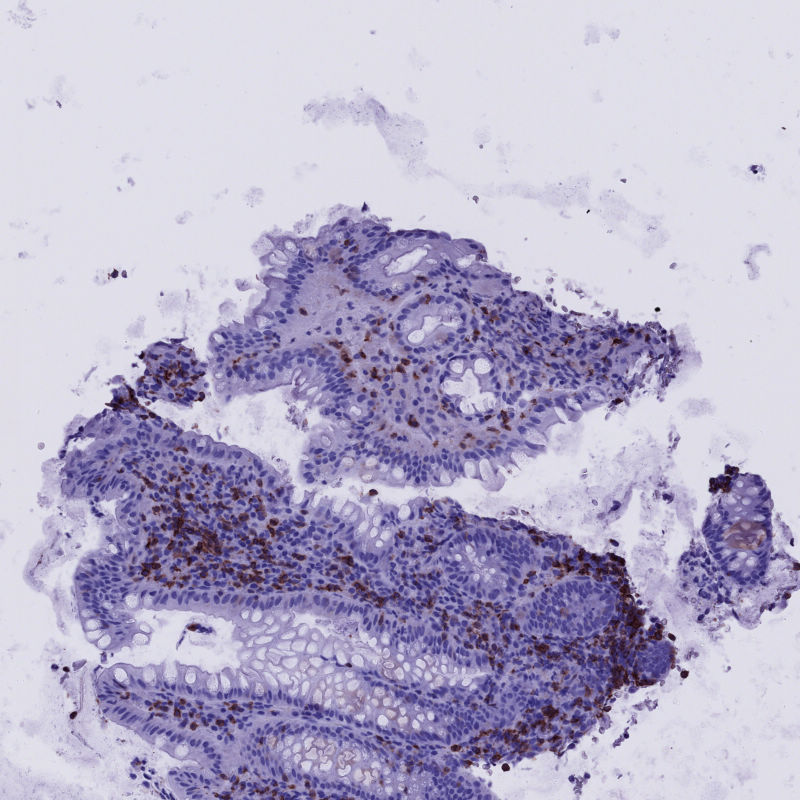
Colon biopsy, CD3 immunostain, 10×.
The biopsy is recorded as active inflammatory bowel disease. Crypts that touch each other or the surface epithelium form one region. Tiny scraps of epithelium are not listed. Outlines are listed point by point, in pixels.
Epithelium makes up about 50% of the tissue, in 7 regions, 1 cut by the border.
Epithelium:
(483, 243) (429, 228) (393, 229) (353, 208) (314, 235) (260, 235) (257, 292) (241, 319) (209, 334) (206, 363) (225, 406) (278, 390) (317, 413) (294, 476) (198, 429) (170, 432) (110, 410) (81, 427) (84, 444) (59, 465) (61, 497) (85, 503) (99, 521) (97, 546) (80, 559) (70, 590) (83, 637) (106, 663) (91, 676) (91, 694) (103, 719) (172, 762) (165, 781) (177, 799) (217, 799) (202, 788) (226, 787) (230, 771) (243, 766) (357, 799) (499, 799) (463, 768) (345, 729) (266, 721) (225, 743) (122, 697) (133, 691) (275, 703) (445, 747) (516, 721) (519, 684) (503, 684) (500, 659) (422, 622) (317, 591) (260, 596) (131, 580) (151, 503) (118, 466) (120, 456) (152, 446) (233, 465) (285, 508) (331, 530) (361, 563) (391, 562) (426, 507) (419, 498) (383, 500) (381, 487) (423, 492) (470, 479) (497, 493) (521, 460) (548, 452) (556, 427) (578, 425) (611, 399) (596, 385) (546, 392) (509, 430) (458, 444) (426, 442) (388, 424) (346, 353) (309, 338) (284, 346) (331, 292) (364, 306) (395, 305) (447, 279) (471, 286) (503, 280); excluding (115, 657) (126, 650) (145, 646) (151, 641) (155, 631) (140, 617) (145, 611) (153, 614) (204, 615) (222, 620) (229, 625) (230, 640) (238, 646) (235, 651) (237, 664) (230, 664) (216, 671) (175, 660) (171, 665) (165, 660) (159, 663) (136, 664) (125, 660) (116, 661)
(463, 305) (448, 295) (419, 297) (398, 314) (392, 324) (392, 341) (404, 354) (432, 355) (451, 346) (469, 328) (469, 315)
(485, 351) (450, 357) (439, 376) (441, 407) (465, 422) (486, 420) (499, 409) (504, 398) (501, 366)
(733, 472) (715, 482) (702, 532) (726, 576) (754, 589) (765, 584) (774, 561) (773, 502) (762, 479)
(441, 549) (443, 574) (472, 596) (489, 600) (508, 597) (541, 560) (540, 551) (524, 536) (488, 528) (455, 536)
(616, 600) (611, 592) (591, 580) (567, 580) (550, 586) (526, 604) (522, 620) (534, 633) (591, 633) (611, 619)
(667, 641) (652, 639) (637, 648) (634, 657) (635, 675) (642, 682) (657, 683) (671, 670) (675, 661) (675, 649)